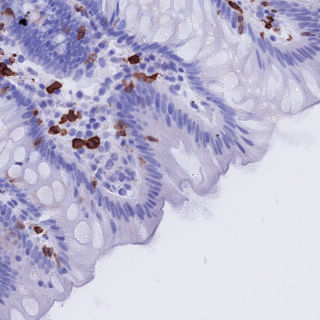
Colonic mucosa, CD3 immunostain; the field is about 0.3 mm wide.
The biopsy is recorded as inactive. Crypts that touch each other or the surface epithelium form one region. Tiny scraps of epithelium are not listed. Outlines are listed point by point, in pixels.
Epithelium:
319,0 258,0 287,22 283,42 229,0 76,0 123,48 177,65 206,111 197,114 150,81 113,97 114,124 140,176 126,198 106,193 64,154 34,101 0,71 0,189 52,241 44,245 0,200 0,319 45,317 116,248 148,245 166,204 180,210 191,195 215,194 231,166 254,169 273,135 283,136 281,118 319,105
0,0 6,28 30,61 60,79 78,82 93,75 89,29 67,0
Epithelium makes up about 75% of the tissue, in 2 regions, 2 cut by the border.